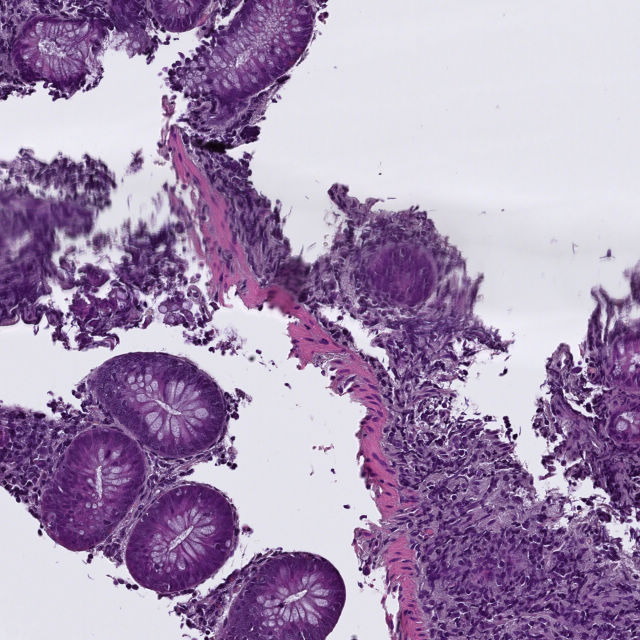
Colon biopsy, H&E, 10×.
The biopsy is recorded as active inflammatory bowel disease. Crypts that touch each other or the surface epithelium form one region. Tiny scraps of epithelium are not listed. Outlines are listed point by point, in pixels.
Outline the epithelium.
144,0 108,0 109,8 98,15 82,11 34,17 11,41 14,65 27,82 74,92 111,38 136,55 149,57 157,44
152,10 162,28 182,33 204,22 211,0 152,0
309,0 247,0 216,39 197,52 180,79 195,100 186,118 192,130 205,133 226,124 252,95 298,61 315,25
398,245 382,253 369,271 368,282 388,302 409,308 431,296 437,277 433,264 423,252
95,373 91,386 98,399 160,455 196,454 211,446 225,425 220,389 182,357 132,352 107,361
639,318 617,335 604,361 605,376 610,384 638,393
119,431 98,428 77,438 43,496 48,533 69,550 85,551 105,540 142,491 145,457
218,490 201,483 181,486 148,510 133,529 126,565 137,582 173,594 203,583 225,564 237,524
626,397 610,414 608,432 621,443 635,444 639,442 639,399
345,584 335,567 318,555 295,553 270,560 246,584 215,637 326,639 343,610
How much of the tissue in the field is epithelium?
About 25%.